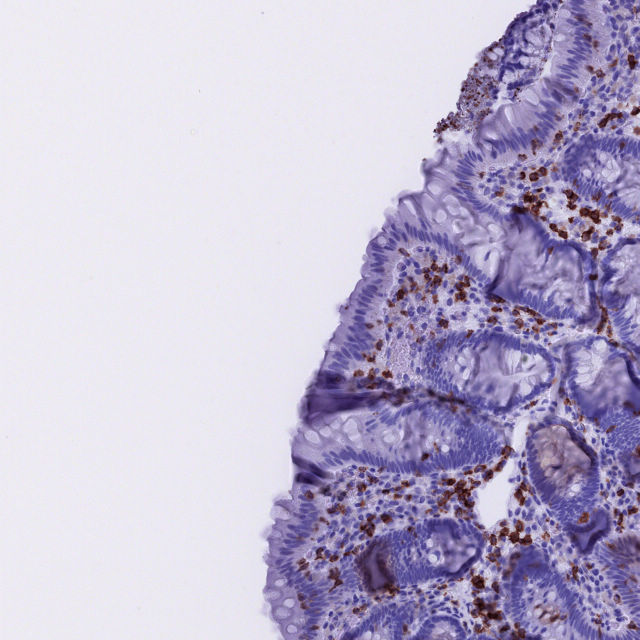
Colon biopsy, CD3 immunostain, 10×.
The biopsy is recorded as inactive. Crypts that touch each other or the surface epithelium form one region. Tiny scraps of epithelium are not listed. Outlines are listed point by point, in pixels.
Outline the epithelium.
(603, 0) (536, 0) (508, 25) (492, 111) (422, 167) (422, 188) (402, 194) (368, 241) (360, 278) (299, 407) (291, 487) (271, 510) (263, 594) (281, 639) (322, 639) (330, 609) (345, 595) (346, 583) (308, 558) (327, 524) (323, 498) (337, 472) (358, 465) (424, 478) (503, 461) (511, 438) (495, 418) (556, 382) (556, 360) (542, 344) (463, 329) (431, 339) (420, 359) (424, 380) (447, 402) (418, 397) (395, 407) (380, 393) (353, 392) (353, 379) (380, 348) (398, 262) (414, 248) (442, 253) (493, 301) (606, 330) (564, 345) (563, 375) (575, 408) (607, 438) (639, 490) (639, 235) (622, 237) (599, 263) (528, 209) (501, 208) (479, 187) (488, 170) (544, 151) (580, 102) (610, 41)
(581, 138) (563, 160) (565, 179) (581, 199) (639, 226) (639, 138)
(548, 413) (525, 436) (530, 481) (577, 552) (595, 558) (628, 620) (619, 629) (597, 625) (568, 577) (525, 545) (510, 555) (504, 576) (511, 639) (639, 639) (639, 533) (609, 538) (613, 519) (600, 501) (597, 453) (570, 421)
(341, 638) (507, 639) (490, 633) (475, 633) (470, 636) (466, 627) (458, 618) (445, 613) (431, 615) (425, 619) (415, 631) (413, 626) (417, 619) (417, 609) (410, 602) (391, 602) (374, 607) (354, 628) (346, 632)
(486, 537) (473, 524) (432, 519) (376, 538) (367, 548) (363, 567) (373, 585) (459, 579) (481, 559)
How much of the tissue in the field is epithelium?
About 65%.